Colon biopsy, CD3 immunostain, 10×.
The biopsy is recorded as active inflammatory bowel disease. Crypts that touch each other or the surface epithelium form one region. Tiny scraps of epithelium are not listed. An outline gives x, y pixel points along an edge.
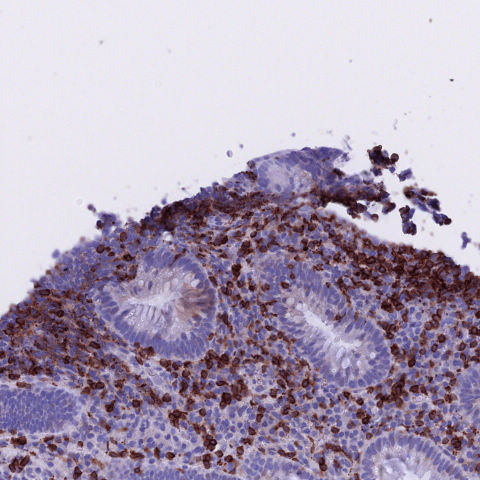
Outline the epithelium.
102,275 96,296 100,313 135,347 160,358 198,358 214,336 216,292 189,257 161,246
350,153 344,146 285,148 251,158 248,169 255,184 267,196 290,201 336,168 343,167 349,162
263,262 257,270 262,299 326,381 364,389 386,375 390,353 383,335 328,280 298,260
475,362 457,382 461,408 472,426 479,430 479,362
0,389 2,434 56,432 68,428 79,417 74,397 61,389 34,384
321,479 295,463 258,454 247,460 238,477 197,469 141,465 131,461 113,462 107,468 109,479
361,461 362,479 468,479 440,449 414,434 394,432 377,439
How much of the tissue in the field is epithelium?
About 25%.